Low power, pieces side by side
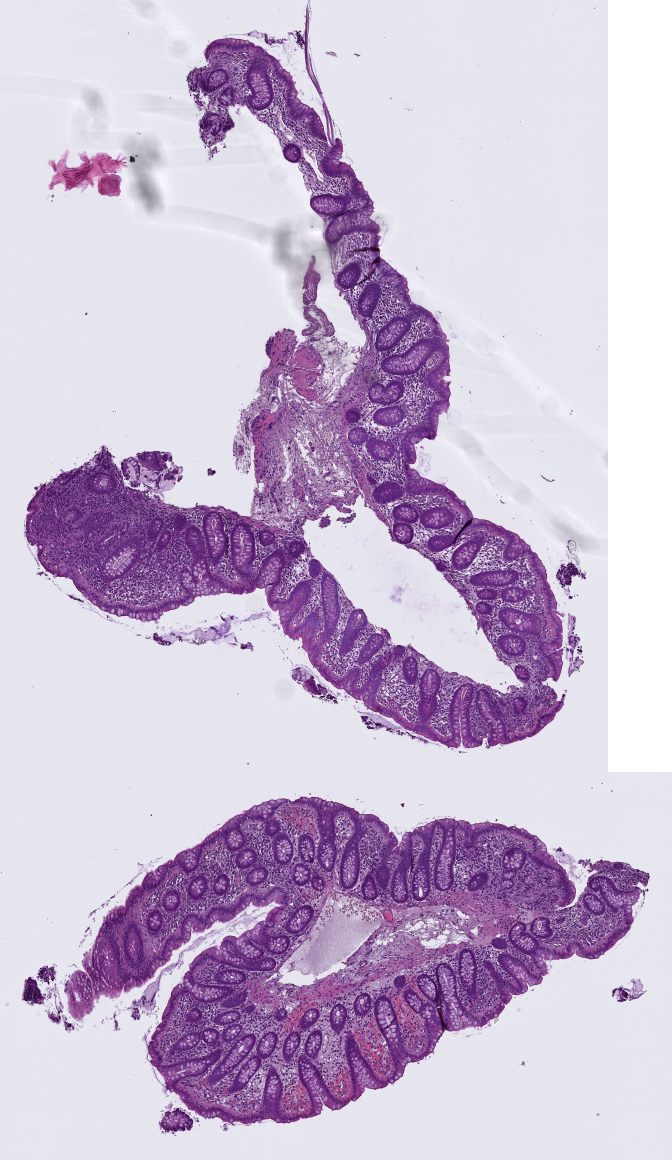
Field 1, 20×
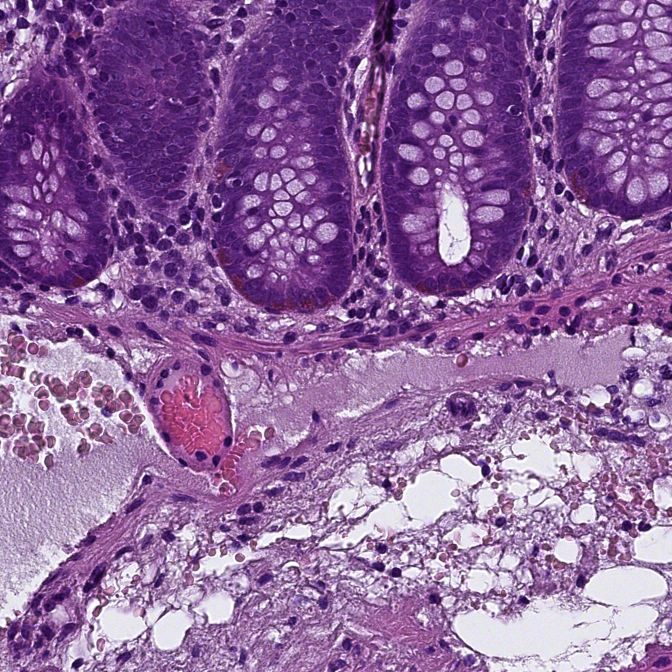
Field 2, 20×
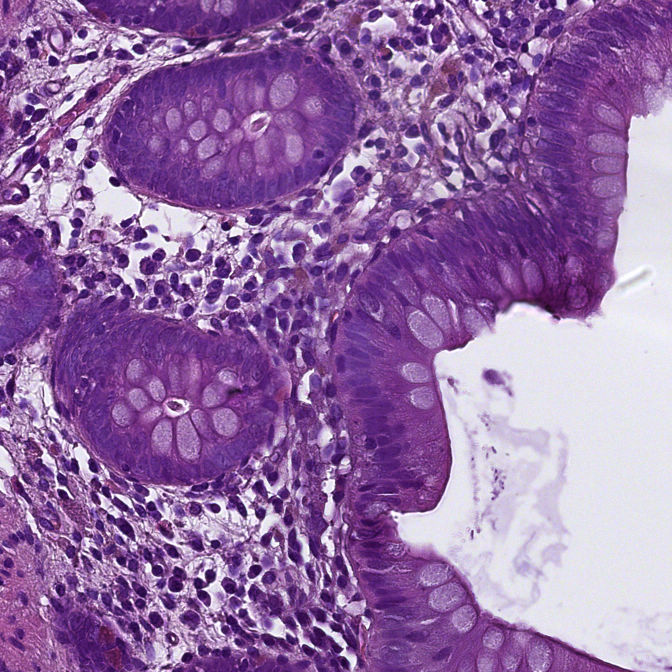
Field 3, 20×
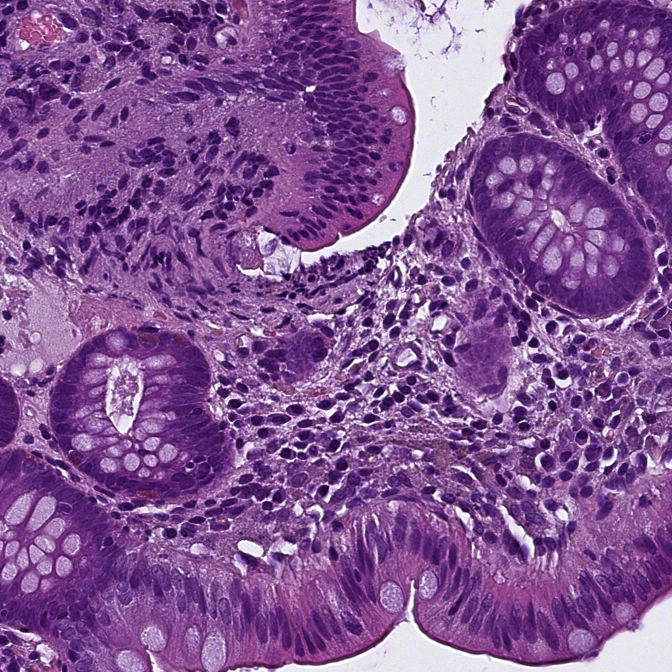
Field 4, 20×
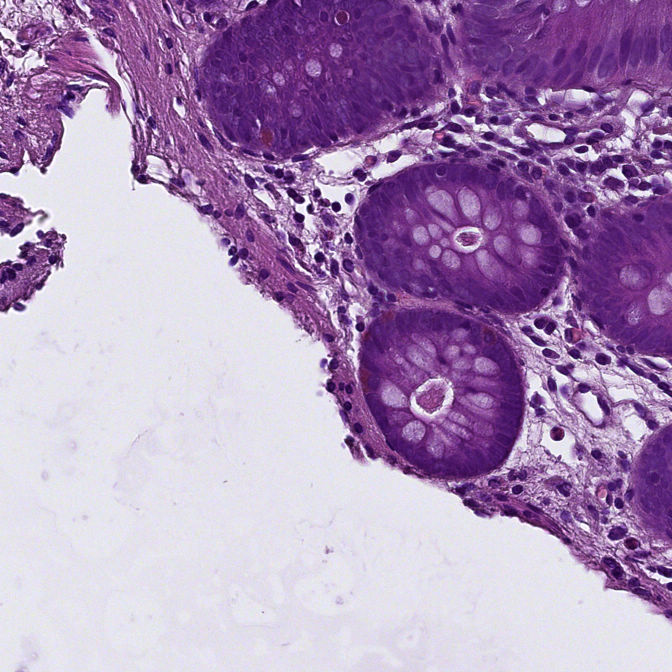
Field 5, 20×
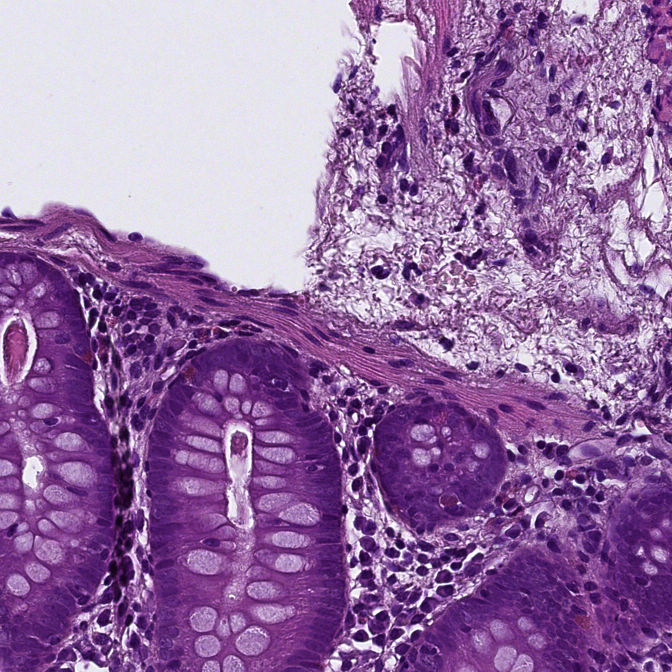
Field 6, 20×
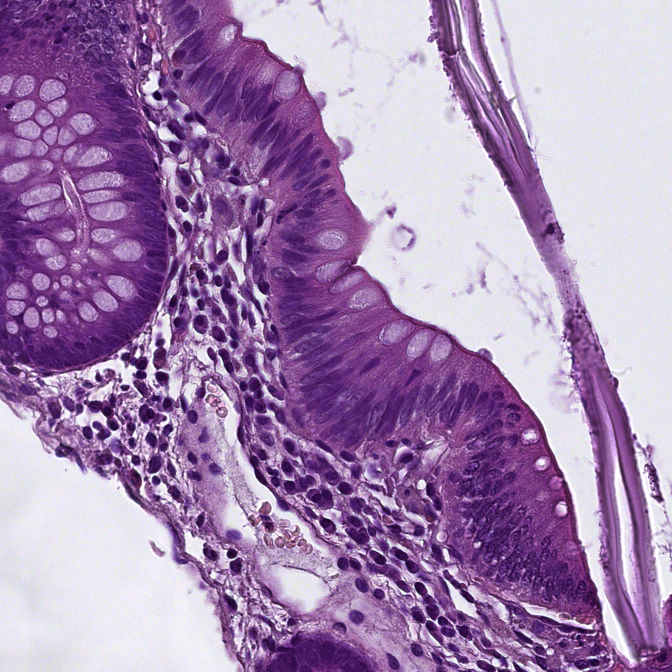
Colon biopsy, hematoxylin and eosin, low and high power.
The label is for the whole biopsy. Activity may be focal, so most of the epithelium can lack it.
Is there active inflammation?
No active colitis: no neutrophils within the epithelium.